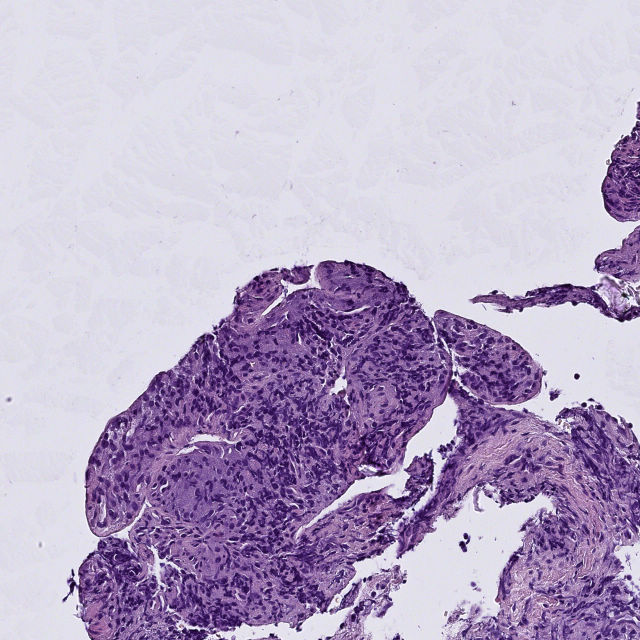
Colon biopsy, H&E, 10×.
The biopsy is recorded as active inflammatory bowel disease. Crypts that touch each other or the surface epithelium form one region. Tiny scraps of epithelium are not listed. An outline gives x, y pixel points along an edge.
There is no epithelium in this field.